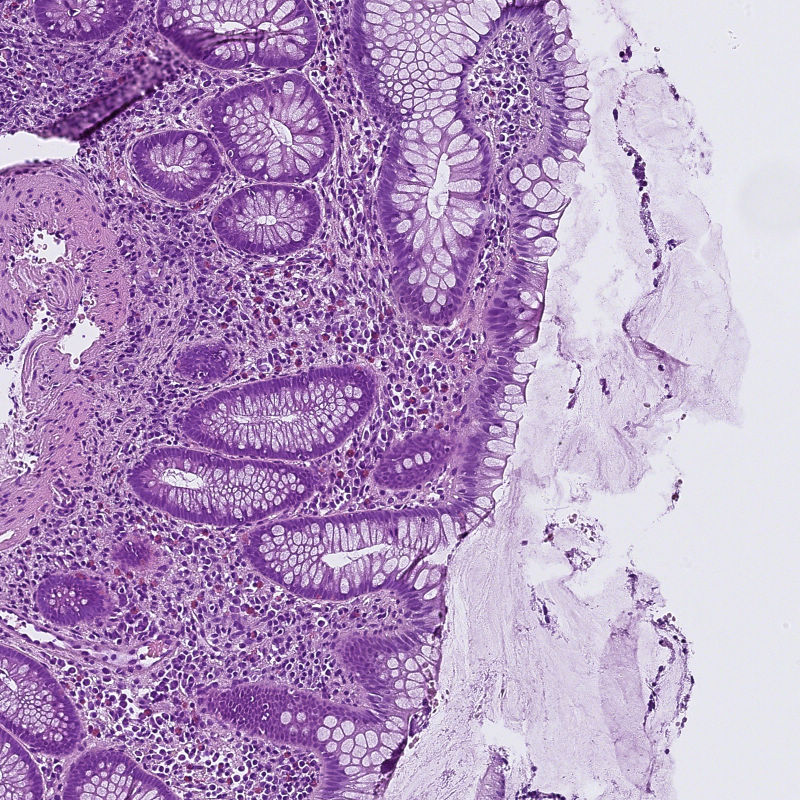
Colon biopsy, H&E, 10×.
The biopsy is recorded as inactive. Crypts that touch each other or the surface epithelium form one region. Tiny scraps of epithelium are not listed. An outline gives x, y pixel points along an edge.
Epithelium:
34,12 49,37 90,43 126,26 137,0 36,0
159,0 162,35 216,69 301,67 319,41 305,0
300,74 241,85 203,109 236,169 259,182 226,198 213,217 219,237 238,251 289,255 307,247 320,226 315,195 294,185 329,163 336,133 320,94
562,0 353,3 351,66 370,110 390,130 376,199 392,253 392,288 414,318 447,324 467,298 494,175 491,146 470,116 468,78 503,27 526,29 548,105 538,146 504,176 513,246 483,315 487,367 467,400 465,437 459,443 438,431 416,434 389,450 374,474 379,485 405,490 430,480 456,455 448,499 435,506 277,520 243,540 249,563 300,598 344,602 389,591 403,607 394,632 349,634 337,649 363,690 364,708 268,682 214,690 204,699 211,716 239,731 312,751 322,764 314,799 385,799 413,717 437,693 448,573 426,557 451,538 465,540 491,517 493,493 515,452 519,406 527,405 537,362 527,362 523,348 538,339 547,258 559,247 559,222 580,192 574,181 585,167 578,156 592,129 589,98 575,95 588,90 587,62 577,59 570,43 572,17; excluding 388,546 387,549 383,549 379,552 373,552 353,558 349,563 337,569 331,567 322,559 327,554 355,552 379,544 385,544; excluding 445,154 445,159 448,162 448,178 450,182 455,184 463,183 464,188 462,190 450,190 447,193 448,201 445,210 441,216 435,217 428,207 429,191 435,182 441,157
141,139 133,149 132,165 149,188 168,200 195,199 218,179 221,158 204,134 170,129
378,379 363,366 324,365 216,393 187,412 183,430 232,458 156,448 134,466 131,488 179,520 220,528 296,508 320,485 297,463 346,441 372,411
233,350 222,341 188,347 179,358 179,372 201,384 221,379 232,367 235,356
36,595 43,617 62,627 93,622 107,613 110,602 103,588 82,574 50,576
133,537 121,543 115,549 112,557 122,568 142,570 150,565 154,557 154,550 146,539
0,644 0,799 42,799 39,769 12,734 41,752 63,757 76,749 83,727 48,669 26,653
62,799 181,799 131,758 113,749 94,749 71,767
505,748 500,746 489,749 489,762 479,780 474,799 510,798 506,775 510,767 509,755
Epithelium makes up about 35% of the tissue, in 12 regions, 6 cut by the border.